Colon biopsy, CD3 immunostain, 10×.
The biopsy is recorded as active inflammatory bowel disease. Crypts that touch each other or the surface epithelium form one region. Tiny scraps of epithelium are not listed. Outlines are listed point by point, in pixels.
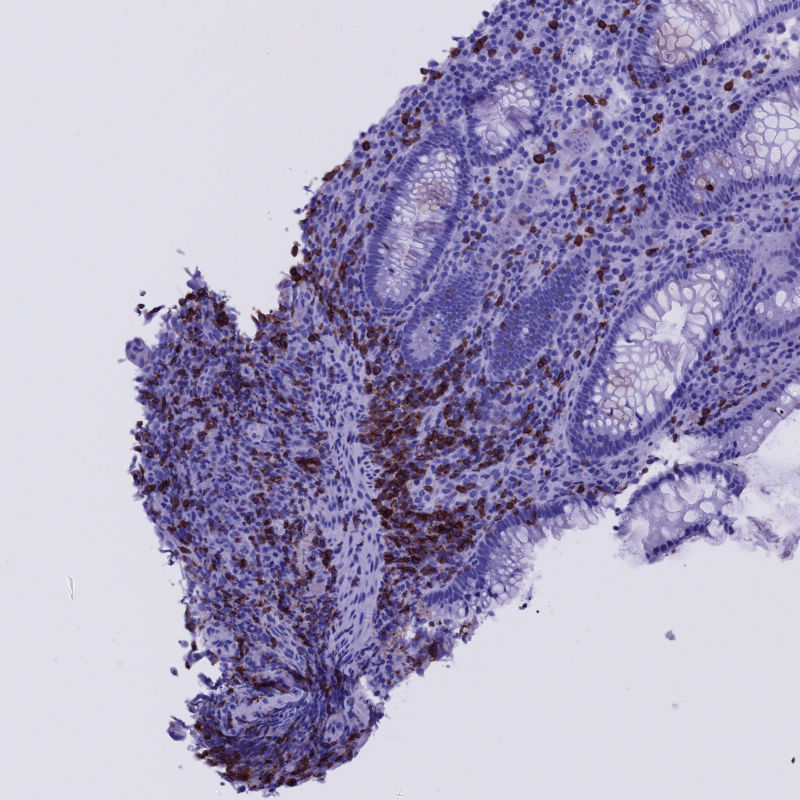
Epithelium:
540,60 518,60 468,97 466,133 455,125 437,127 393,178 374,219 364,267 365,291 378,308 403,310 424,289 467,206 472,164 504,161 537,133 548,99 548,72
629,79 641,90 676,83 752,34 799,17 799,0 649,0 629,43
799,62 682,156 667,184 671,215 707,217 752,192 799,190
585,253 573,256 507,314 495,332 490,367 496,375 516,372 527,365 573,315 590,273 590,260
799,223 777,239 710,250 675,266 624,308 569,419 566,437 578,457 615,456 665,424 756,277 770,275 741,318 741,336 777,341 799,328
478,262 438,285 408,318 399,339 401,362 424,371 447,359 479,304 482,267
799,362 732,415 688,426 705,461 654,478 622,511 616,535 633,546 636,558 653,564 689,540 721,541 735,533 735,513 750,484 748,458 799,410
613,492 599,488 584,495 529,504 499,519 479,545 473,564 451,585 421,598 421,617 461,620 509,602 533,566 535,549 550,538 559,540 567,531 596,525 615,508
Epithelium makes up about 30% of the tissue, in 8 regions, 4 cut by the border.